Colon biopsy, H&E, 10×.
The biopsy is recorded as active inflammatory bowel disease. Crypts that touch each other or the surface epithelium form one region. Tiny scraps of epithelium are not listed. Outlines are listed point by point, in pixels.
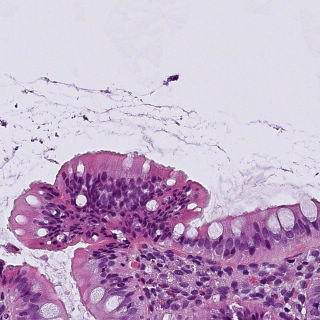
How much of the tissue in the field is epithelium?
About 65%.
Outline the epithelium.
9,218 16,238 31,250 76,247 71,275 82,305 94,319 140,319 128,268 132,244 247,262 295,253 319,241 319,201 313,202 312,215 296,203 206,221 208,191 181,170 139,151 77,155 52,183 33,183 15,201
0,258 0,293 11,302 12,319 72,319 53,283 37,268 8,264
193,319 278,319 263,307 245,301 228,301 207,305